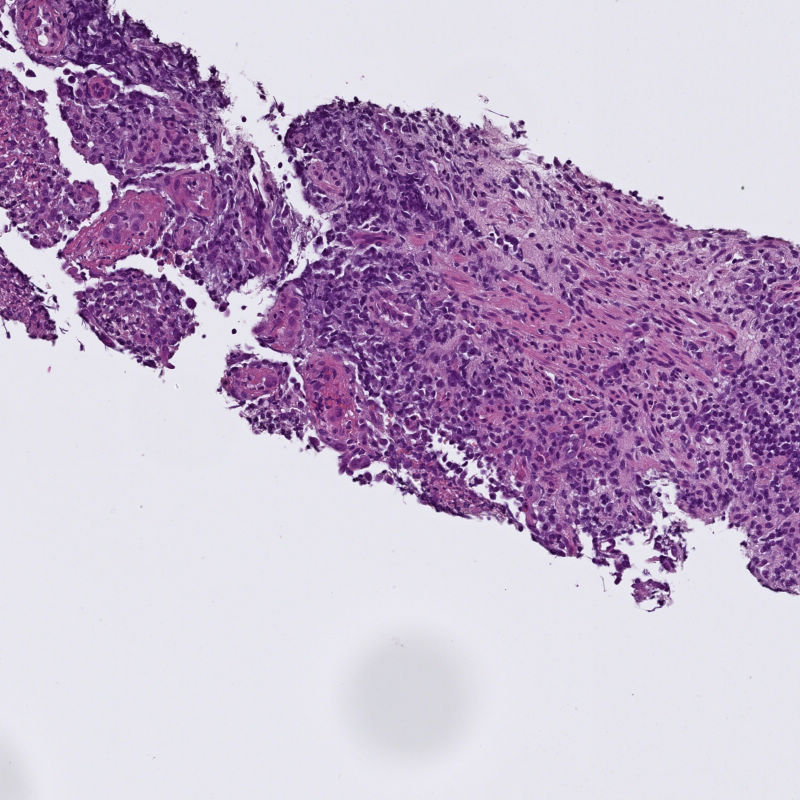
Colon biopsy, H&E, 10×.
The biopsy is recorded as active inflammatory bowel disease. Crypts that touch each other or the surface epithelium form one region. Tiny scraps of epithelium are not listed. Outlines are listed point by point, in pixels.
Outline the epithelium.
There is no epithelium in this field.